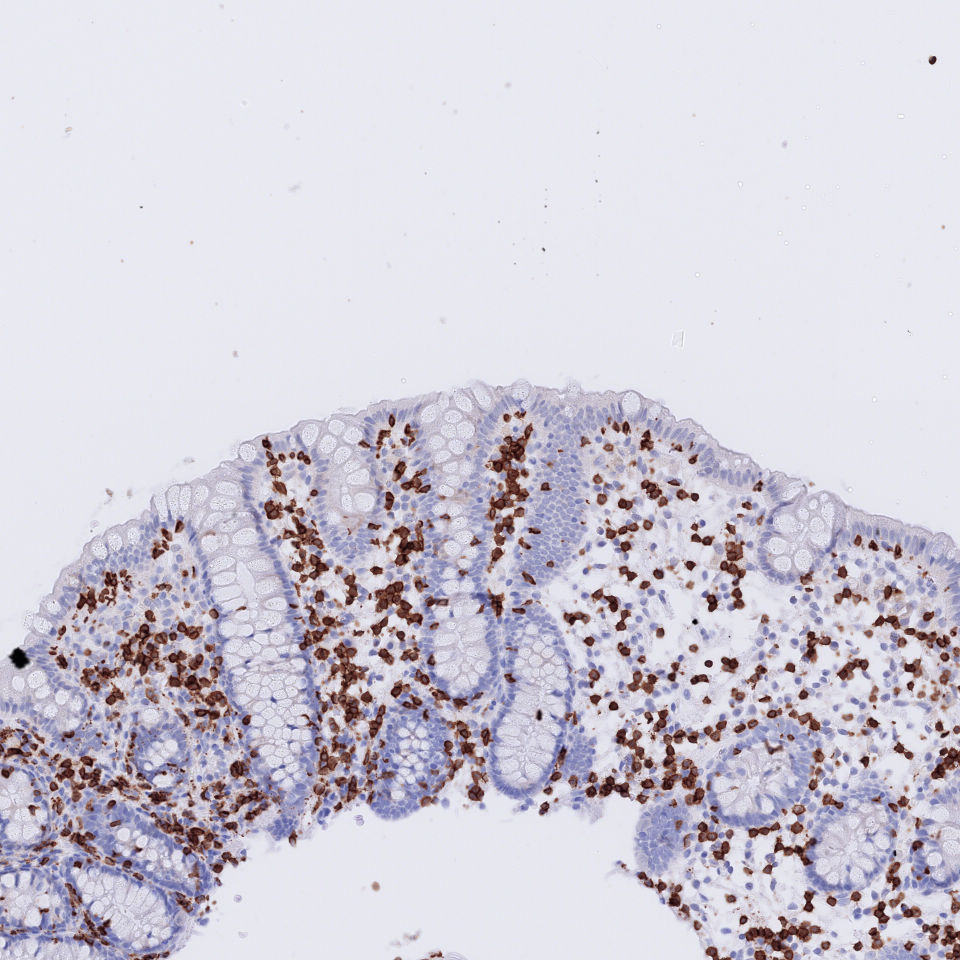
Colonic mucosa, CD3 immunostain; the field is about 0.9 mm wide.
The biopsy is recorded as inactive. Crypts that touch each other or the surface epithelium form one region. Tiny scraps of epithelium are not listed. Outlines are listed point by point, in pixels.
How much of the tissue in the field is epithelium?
About 50%.
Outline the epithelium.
959,549 943,532 869,513 826,489 809,493 801,478 762,469 634,389 478,380 243,441 235,459 170,485 165,516 153,495 138,518 96,535 61,570 23,643 0,664 0,721 24,720 59,750 80,752 94,708 57,665 67,622 118,579 152,569 181,537 200,571 214,669 252,771 276,809 266,830 295,845 325,763 326,709 300,592 266,527 259,490 273,465 309,466 310,518 342,565 359,569 383,549 389,528 379,463 383,441 395,432 407,438 427,565 416,589 417,646 434,689 459,711 504,680 487,774 511,800 539,794 566,737 575,665 542,591 577,559 589,532 587,457 608,433 639,434 683,459 705,484 760,495 769,509 755,560 780,587 811,581 839,553 884,552 940,582 959,641; excluding 529,420 541,429 539,484 513,552 509,601 502,623 496,625 490,602 495,516 487,477 489,460 500,429 516,419
0,760 0,849 36,851 53,831 55,816 48,792 34,771
142,709 133,717 127,745 128,761 138,780 147,786 163,790 179,788 189,779 194,766 189,733 180,718 166,706
428,702 406,702 391,711 382,724 378,748 380,784 370,800 371,808 382,819 408,817 431,802 445,784 452,761 453,730 440,710
582,732 575,735 560,766 560,775 569,785 585,782 595,763 594,742 590,736
808,726 770,716 720,751 705,791 711,813 723,825 758,834 799,804 824,746
214,876 192,848 128,801 89,800 78,825 107,860 75,853 58,872 28,863 1,868 0,959 171,952 187,929 181,898 203,900
676,803 645,812 638,822 635,855 649,876 667,872 690,842 685,835 689,813
875,771 862,772 826,805 807,839 803,874 826,895 862,893 898,855 899,801
959,775 927,798 930,813 943,808 948,816 939,821 922,814 914,824 910,875 916,891 925,897 959,884
872,959 928,959 917,947 903,941 893,943